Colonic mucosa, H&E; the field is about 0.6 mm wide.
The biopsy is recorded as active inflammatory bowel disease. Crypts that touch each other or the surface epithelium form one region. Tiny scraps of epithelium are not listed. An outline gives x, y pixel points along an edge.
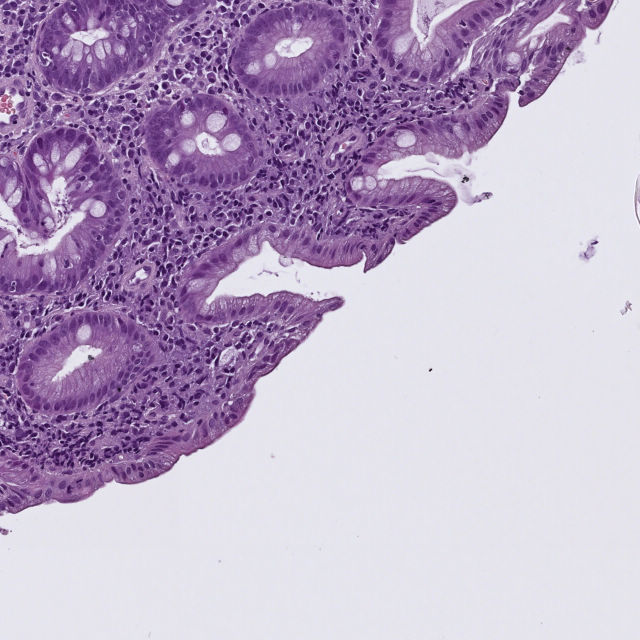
Epithelium:
615,0 476,0 441,21 422,40 412,27 415,0 381,0 374,47 382,63 393,74 418,86 432,85 450,75 471,52 472,66 495,83 494,89 472,111 392,127 365,151 344,177 346,192 359,205 406,207 413,214 412,220 397,232 368,241 355,237 336,238 303,222 295,225 264,223 190,266 183,275 178,297 180,309 188,320 212,326 250,318 278,320 285,323 279,340 253,367 237,392 198,410 189,422 175,425 144,452 118,464 109,463 86,474 60,478 43,475 15,456 1,455 0,476 5,486 0,499 0,516 49,502 79,502 112,482 141,484 144,479 167,473 182,456 212,445 238,425 250,408 256,380 268,374 315,330 326,312 339,308 344,301 339,296 313,300 289,291 214,296 219,283 247,260 258,256 266,242 282,256 323,269 347,268 361,262 372,268 386,258 396,241 403,244 446,217 458,200 449,184 420,175 384,178 383,166 410,156 438,155 455,160 487,145 505,121 510,94 517,93 521,107 539,99 586,37 587,31 597,29 605,21
39,69 58,90 103,90 150,66 169,31 195,19 211,0 69,0 43,26
151,112 146,121 146,148 165,175 198,190 238,187 256,170 260,155 243,119 219,98 187,97
335,10 304,2 259,17 232,53 240,81 270,99 290,101 311,93 348,48 347,27; excluding 312,44 306,50 297,56 282,56 276,50 276,46 284,40 296,41 301,39 310,39
81,130 59,128 41,135 20,163 0,155 0,198 32,238 47,240 62,221 83,214 53,250 21,253 14,234 0,227 2,294 74,290 104,261 124,228 129,199 122,178
157,344 120,313 85,311 57,325 25,352 17,383 26,402 40,414 90,410 117,400 148,376 162,359; excluding 100,350 100,353 98,355 88,355 85,362 62,377 58,376 58,373 63,369 67,359 77,348 88,347
Epithelium makes up about 50% of the tissue, in 6 regions, 3 cut by the border.